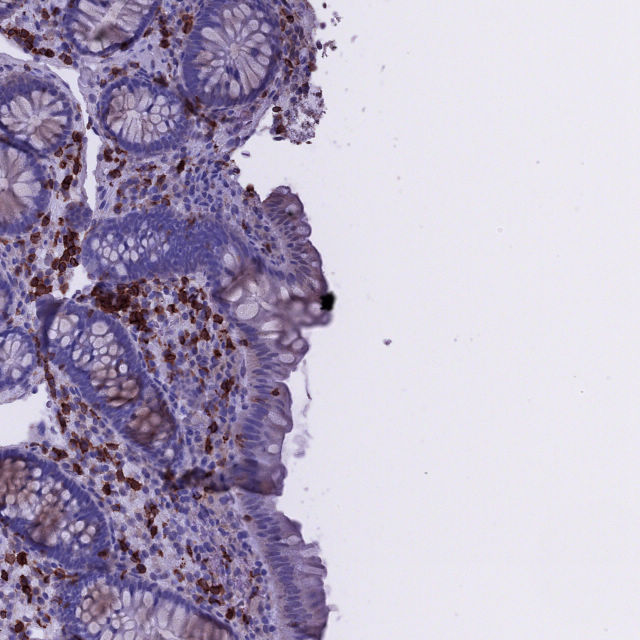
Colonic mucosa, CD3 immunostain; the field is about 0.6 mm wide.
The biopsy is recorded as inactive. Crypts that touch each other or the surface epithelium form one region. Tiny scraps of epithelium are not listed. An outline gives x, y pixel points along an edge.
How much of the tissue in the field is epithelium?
About 50%.
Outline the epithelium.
27,73 0,85 0,234 31,230 50,207 42,160 58,153 74,128 74,98
65,36 77,55 107,58 138,41 163,0 70,0 63,16
105,88 97,106 100,126 126,151 141,157 168,153 193,134 191,107 171,88 134,76 118,78
208,0 184,41 181,77 198,104 252,103 278,71 281,24 266,0
98,221 81,244 88,270 115,284 199,274 247,353 249,399 237,426 238,461 230,478 269,569 279,639 323,639 327,569 301,527 278,508 287,475 285,441 293,427 287,382 309,350 307,332 333,311 302,201 278,187 263,205 287,256 283,268 271,266 224,219 185,215 165,204
0,272 0,393 23,386 39,365 32,337 9,324 15,313 15,292
41,301 41,342 52,362 154,465 167,473 182,467 180,428 126,330 94,309 60,299
0,449 0,527 75,572 54,595 56,636 37,639 241,639 180,594 116,573 111,523 54,463